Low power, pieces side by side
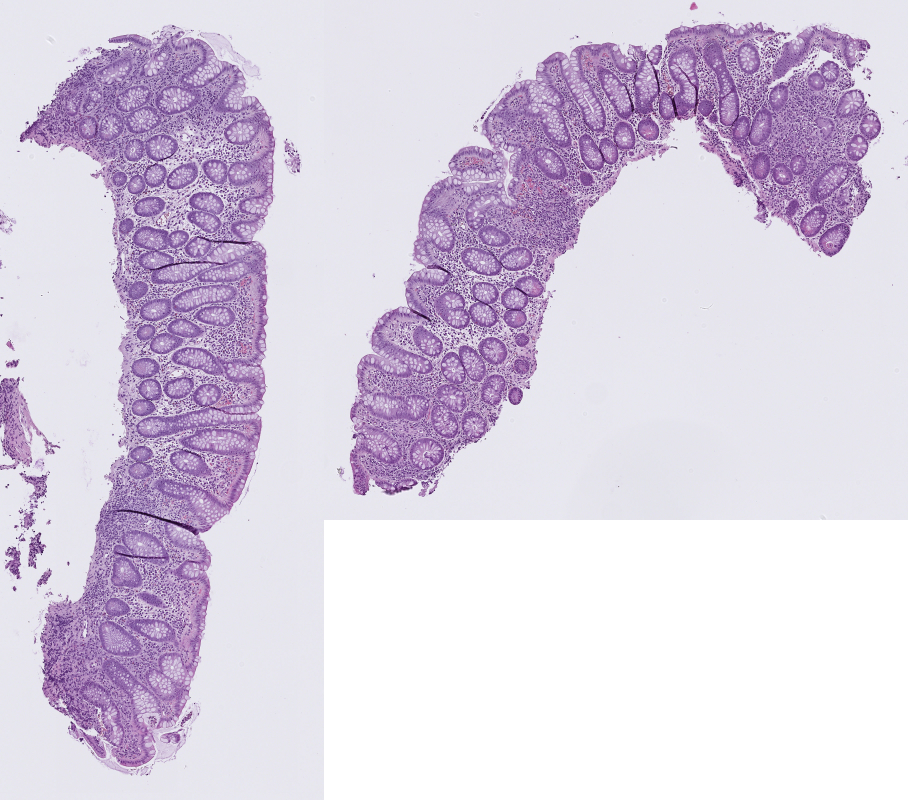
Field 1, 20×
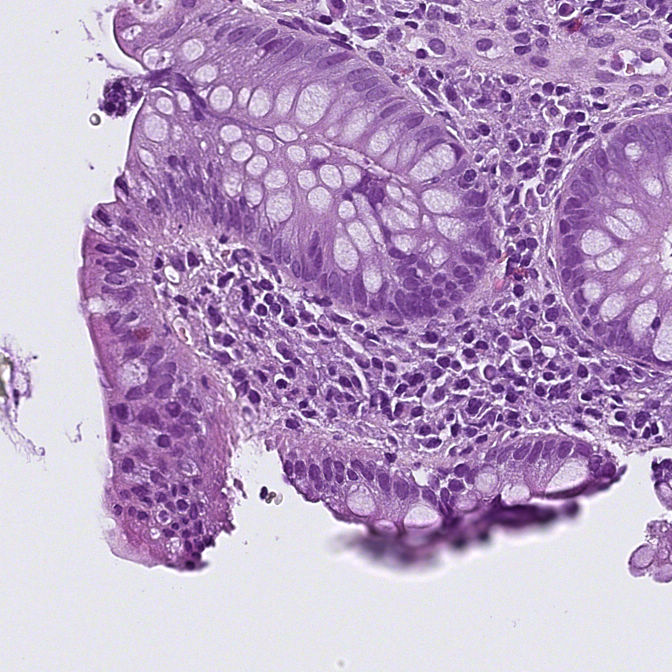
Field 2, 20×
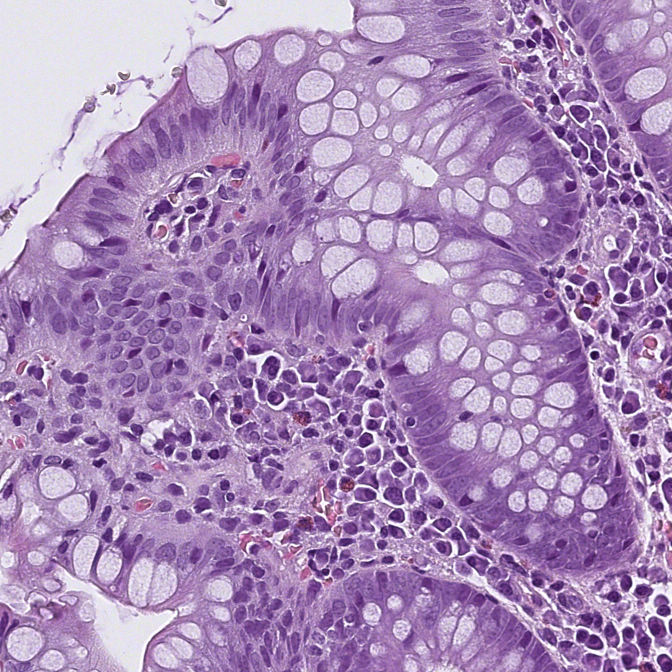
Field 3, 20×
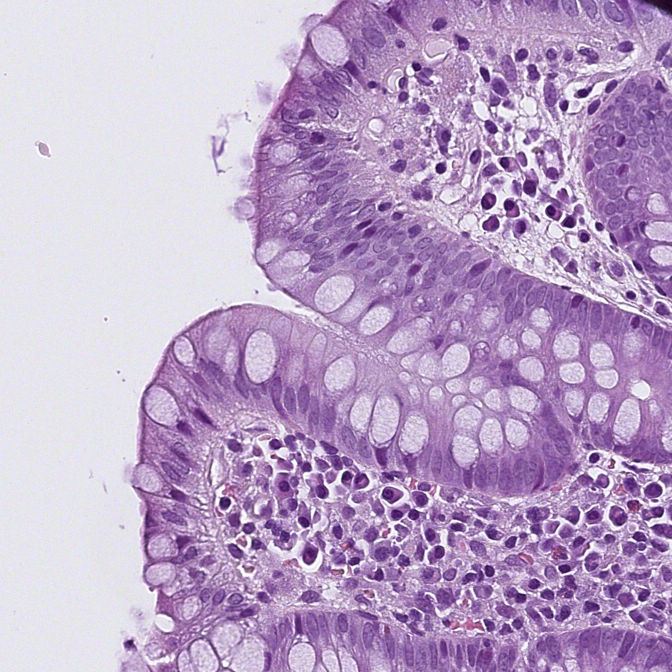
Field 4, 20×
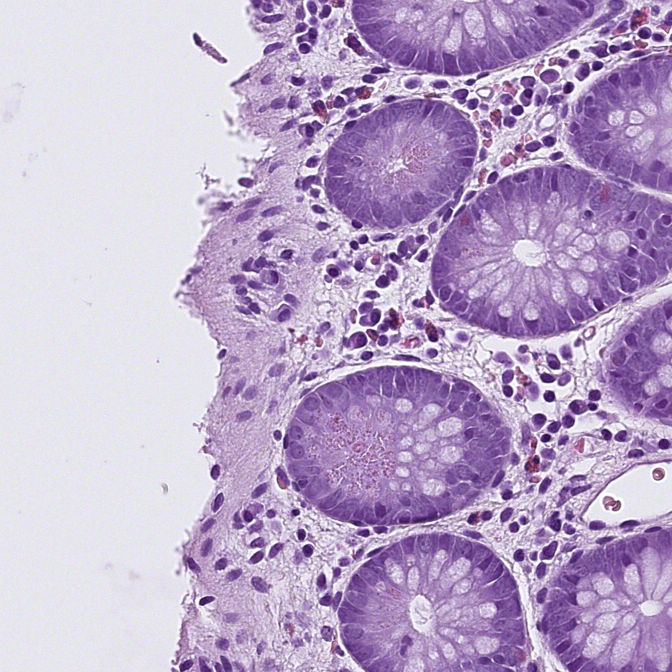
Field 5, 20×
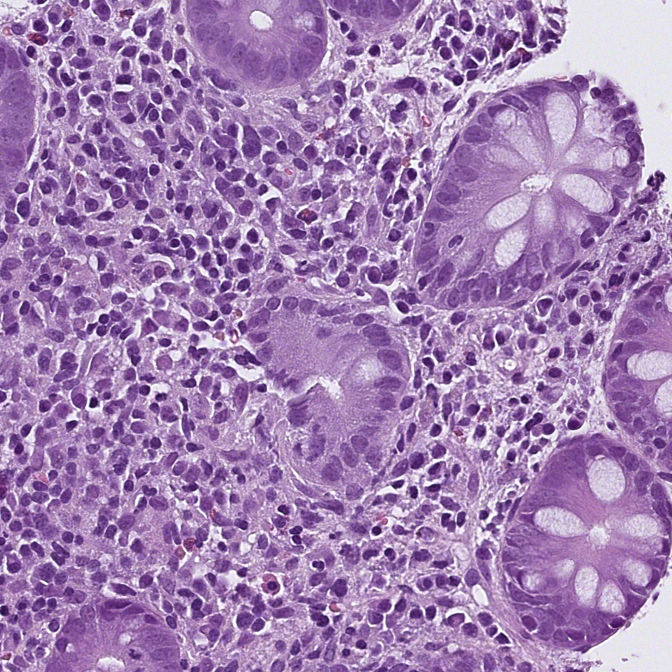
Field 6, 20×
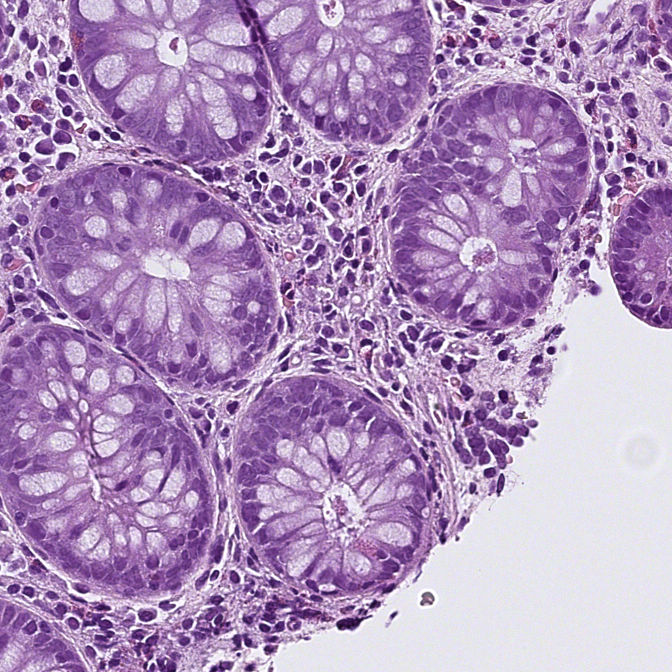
Endoscopic colon biopsy, H&E.
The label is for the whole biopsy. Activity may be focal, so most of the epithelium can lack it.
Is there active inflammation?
Colonic mucosa without active inflammation.